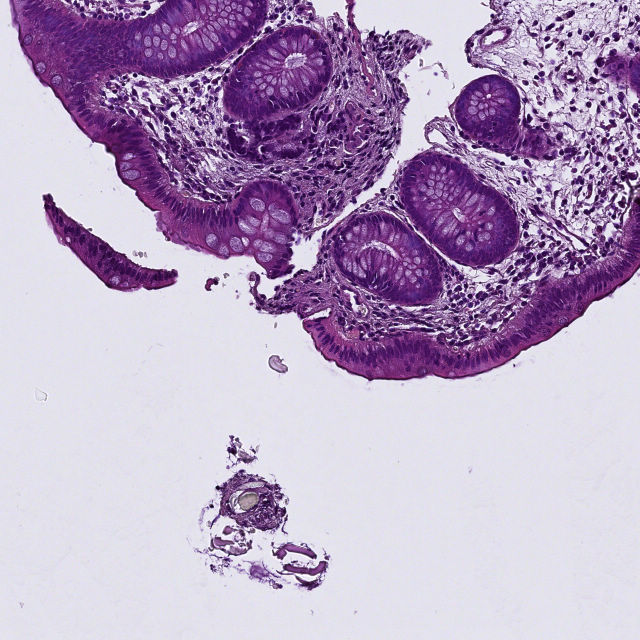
Colonic mucosa, H&E; the field is about 0.6 mm wide.
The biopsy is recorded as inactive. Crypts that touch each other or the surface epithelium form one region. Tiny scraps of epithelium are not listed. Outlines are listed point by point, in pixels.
Epithelium:
10,0 38,79 114,157 122,182 173,240 224,260 252,258 268,278 282,277 300,218 285,186 254,181 231,205 187,197 163,170 142,124 100,101 103,82 114,75 172,80 222,61 263,26 269,0 167,0 127,21 86,18 60,0
308,27 284,27 256,43 226,83 223,105 239,121 225,135 244,160 266,164 306,153 312,129 298,110 320,95 334,70 328,45
460,93 454,114 461,128 477,144 504,155 546,163 558,157 558,151 544,131 521,127 520,96 515,85 498,74 482,76
611,56 608,59 606,72 610,77 618,80 628,79 639,98 639,56 634,58
43,196 47,219 59,240 106,286 125,293 155,291 176,280 173,270 147,268 117,252 58,208 49,194
639,194 613,255 576,275 543,282 518,314 483,343 452,349 406,332 379,340 345,337 332,316 308,317 303,326 328,361 369,381 456,380 490,372 553,337 639,269
334,229 331,254 346,279 403,306 423,305 439,296 443,272 437,257 394,216 385,212 352,215
410,161 401,199 417,228 443,253 471,267 499,263 512,253 520,225 499,191 446,154 428,151
Epithelium makes up about 45% of the tissue, in 8 regions, 3 cut by the border.